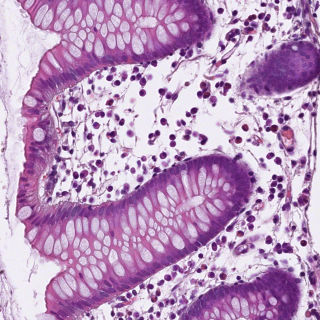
Colonic mucosa, H&E; the field is about 0.3 mm wide.
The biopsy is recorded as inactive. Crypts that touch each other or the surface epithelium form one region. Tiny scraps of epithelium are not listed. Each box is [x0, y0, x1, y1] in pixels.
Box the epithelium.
[15, 0, 253, 319]
[247, 41, 319, 96]
[179, 269, 302, 319]
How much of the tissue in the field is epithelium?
About 45%.